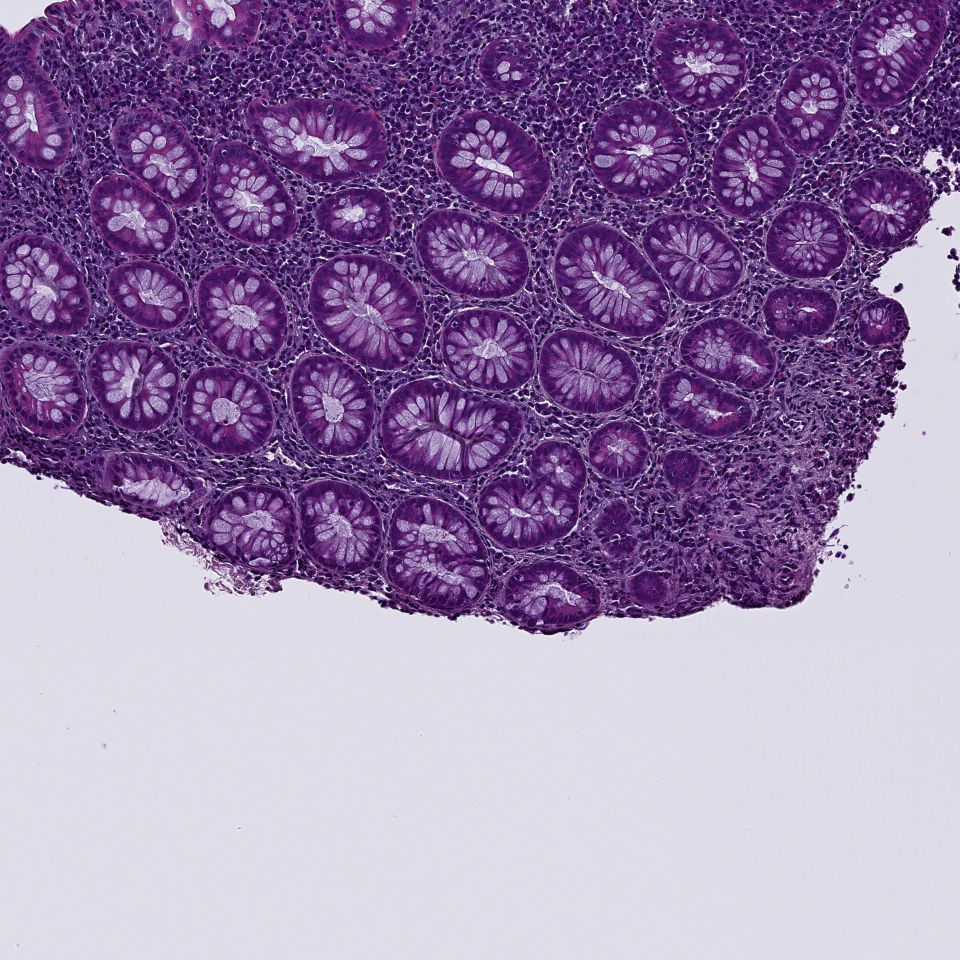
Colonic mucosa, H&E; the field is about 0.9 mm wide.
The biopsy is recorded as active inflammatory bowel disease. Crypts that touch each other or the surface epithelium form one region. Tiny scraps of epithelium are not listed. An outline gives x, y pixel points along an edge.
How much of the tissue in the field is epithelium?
About 50%.
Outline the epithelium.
96,0 58,2 16,32 0,23 0,138 24,163 51,169 67,156 72,143 70,124 39,64 38,53 42,45 71,30
136,111 120,122 114,141 124,165 141,182 125,177 103,182 91,201 101,235 114,247 155,256 170,247 177,230 159,198 178,207 196,202 204,170 191,140 176,123 152,111
141,0 157,11 159,34 166,45 185,58 211,43 228,47 248,43 257,31 262,0
248,109 248,127 262,149 313,181 367,177 386,161 380,123 347,103 300,99 289,105 254,103
335,15 351,43 367,49 381,48 404,33 416,0 335,0
453,122 440,141 438,162 458,192 507,215 540,202 551,171 531,137 490,113 470,113
497,40 483,54 480,72 491,89 499,93 517,93 535,79 538,59 521,42
630,100 598,124 589,166 616,194 646,199 677,183 691,154 678,121 664,107 646,99
670,22 654,41 659,76 668,92 684,104 704,109 734,96 747,72 741,42 724,27 706,21
831,65 817,58 800,63 776,100 779,126 767,117 752,117 719,146 712,182 727,212 746,218 770,209 792,178 796,160 789,149 806,154 833,137 846,94
941,0 889,0 862,23 852,65 859,92 870,104 885,108 899,102 931,63 945,30
5,246 0,253 0,291 11,311 48,333 80,330 91,308 84,280 64,251 31,234
220,147 211,159 207,194 222,228 255,245 285,239 296,217 283,184 268,163 243,144
329,261 310,292 314,320 324,336 371,367 395,369 412,360 422,345 426,318 410,283 378,258 343,255
317,213 321,227 330,237 353,244 381,239 388,233 392,220 387,199 371,189 343,189 330,196
421,226 417,249 423,263 451,291 473,298 500,299 516,293 525,283 529,272 527,252 519,239 501,226 455,210 437,211
744,262 710,222 666,215 643,239 652,266 619,232 585,226 560,247 554,277 559,296 576,313 620,334 643,337 666,323 668,287 689,302 711,302 735,288
797,202 773,222 766,251 770,262 785,275 815,280 827,276 842,262 848,240 830,209 813,202
899,169 874,170 854,183 843,204 852,230 868,246 895,247 912,237 926,217 929,208 926,192 911,174
8,351 0,372 14,414 25,426 43,435 54,436 74,429 82,420 87,397 73,360 38,343 20,344
103,344 89,362 89,378 106,413 116,423 136,431 152,429 169,419 181,384 172,360 159,348 144,343
113,273 110,295 118,308 138,324 168,330 188,314 190,297 185,284 157,263 137,261
196,373 184,393 183,421 188,432 212,451 227,455 263,446 274,414 262,385 231,368
221,267 203,280 198,291 202,327 221,353 248,363 265,361 285,340 285,305 260,274
304,360 291,382 294,414 301,432 315,449 326,454 346,456 357,452 369,439 375,418 375,404 365,381 336,358 313,356
388,402 382,417 385,450 402,467 430,478 462,481 493,469 522,430 515,408 438,379 411,383
446,327 441,340 442,358 450,373 466,385 502,392 519,387 532,376 533,341 525,326 510,314 468,310
545,343 539,362 540,380 555,403 576,412 599,414 618,410 634,398 640,378 622,350 574,330 559,332
727,317 703,322 682,340 680,356 699,375 684,370 675,372 659,389 660,403 673,420 709,438 723,438 743,430 753,414 747,402 725,392 710,379 754,391 771,380 777,365 766,342
764,306 770,330 784,341 822,335 832,326 837,313 833,297 818,288 778,288
896,301 881,298 867,304 856,316 857,331 864,341 870,345 885,345 893,342 907,328 907,317
100,470 100,481 114,498 147,509 173,509 202,500 207,492 175,462 145,452 121,450 113,453
383,527 377,507 361,489 321,481 300,495 297,508 282,491 266,484 235,490 205,510 196,534 206,549 235,564 277,572 295,558 298,511 304,546 314,561 340,574 355,574 377,556
406,499 391,519 390,580 435,610 451,612 475,605 490,579 487,551 478,531 444,502 428,497
569,444 541,445 531,459 529,480 503,478 482,492 478,518 495,541 521,550 559,539 573,528 587,470
615,421 602,427 592,437 589,460 603,476 624,481 643,472 650,448 645,434 635,423
616,502 605,509 599,518 596,531 608,551 621,554 633,547 634,526 629,509 623,503
671,452 664,458 663,473 667,481 679,489 692,487 701,471 700,459 688,451
503,591 506,614 530,629 565,629 582,624 598,612 601,603 598,589 587,578 554,561 519,567
632,580 630,589 634,597 645,605 653,606 661,603 668,594 667,584 655,572 643,572